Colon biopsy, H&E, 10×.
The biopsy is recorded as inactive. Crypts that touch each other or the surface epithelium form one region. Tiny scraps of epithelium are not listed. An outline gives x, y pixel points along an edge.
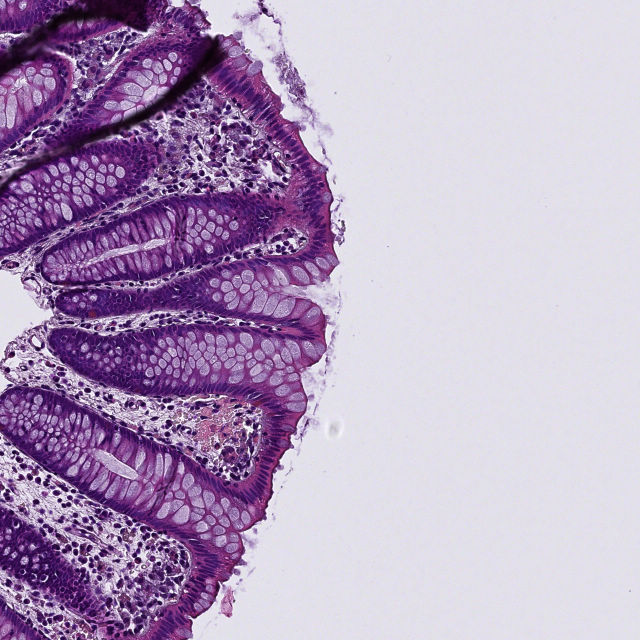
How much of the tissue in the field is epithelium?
About 65%.
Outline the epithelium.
65,58 42,49 0,49 0,156 67,96 73,70
0,0 0,34 37,28 43,40 57,43 121,27 159,26 166,34 132,51 62,137 69,148 30,160 0,187 0,259 129,197 162,156 137,139 101,139 172,109 202,79 267,137 281,162 275,169 286,176 282,192 273,196 232,191 165,197 62,239 36,263 57,291 58,310 73,318 201,311 280,328 197,322 102,336 64,327 48,338 61,362 101,385 146,397 228,397 257,408 260,445 245,479 217,477 180,450 51,390 19,385 0,396 0,432 89,498 188,548 191,570 177,600 142,635 123,639 189,639 194,620 242,562 245,533 266,516 271,464 281,463 308,408 303,374 327,349 321,306 291,290 320,286 340,262 327,172 307,149 298,122 283,116 284,104 259,62 234,36 210,35 196,7 170,0; excluding 305,237 304,246 291,255 260,255 242,261 233,261 221,265 215,265 193,275 188,275 169,282 156,289 114,289 112,287 113,284 119,282 140,283 159,279 170,273 191,267 195,264 203,264 260,242 283,227 295,227
0,505 0,569 50,594 72,612 94,622 101,620 104,607 86,575 30,524
0,595 0,639 48,639 24,621